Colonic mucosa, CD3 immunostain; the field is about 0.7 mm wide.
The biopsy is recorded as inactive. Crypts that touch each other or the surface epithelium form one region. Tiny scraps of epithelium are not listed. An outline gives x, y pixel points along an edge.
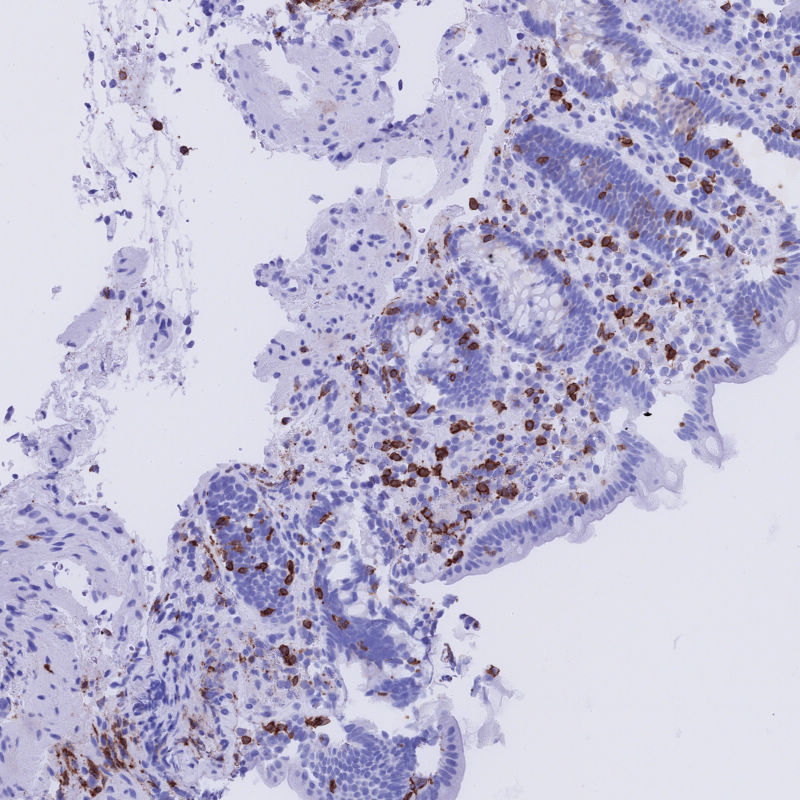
Epithelium:
(513, 0) (524, 29) (551, 42) (551, 55) (560, 75) (579, 96) (607, 106) (617, 121) (707, 166) (774, 215) (776, 256) (770, 275) (732, 287) (731, 277) (739, 268) (739, 257) (712, 222) (673, 201) (613, 151) (544, 125) (521, 132) (512, 145) (514, 153) (570, 203) (604, 218) (634, 242) (670, 262) (696, 296) (710, 297) (725, 311) (734, 340) (713, 360) (703, 361) (695, 368) (684, 396) (689, 408) (675, 431) (681, 441) (690, 444) (695, 458) (721, 467) (732, 456) (734, 446) (716, 422) (716, 386) (748, 383) (768, 375) (799, 342) (799, 229) (796, 213) (787, 211) (781, 199) (753, 180) (752, 170) (734, 142) (726, 137) (712, 139) (704, 132) (710, 124) (736, 128) (737, 138) (749, 131) (762, 143) (765, 153) (778, 152) (798, 161) (799, 143) (770, 131) (749, 113) (670, 68) (660, 78) (652, 78) (646, 71) (657, 53) (635, 32) (619, 0) (579, 0) (578, 4) (575, 0)
(634, 0) (643, 19) (664, 38) (714, 54) (735, 48) (737, 22) (752, 8) (752, 0) (737, 0) (725, 16) (718, 16) (694, 0)
(792, 0) (780, 11) (776, 20) (776, 26) (784, 32) (799, 34) (799, 0)
(447, 236) (450, 260) (501, 337) (554, 365) (584, 359) (597, 334) (597, 308) (546, 250) (475, 221)
(389, 304) (375, 323) (373, 339) (399, 411) (412, 418) (484, 412) (496, 392) (497, 376) (482, 344) (433, 299)
(636, 364) (610, 353) (595, 354) (587, 364) (590, 404) (597, 417) (606, 421) (620, 408) (628, 411) (616, 437) (610, 474) (588, 491) (563, 491) (516, 517) (495, 522) (436, 574) (437, 581) (448, 586) (466, 577) (488, 574) (557, 538) (580, 542) (595, 522) (627, 498) (641, 499) (668, 485) (666, 460) (634, 423) (639, 416) (648, 415) (657, 401) (652, 384)
(221, 475) (209, 484) (204, 501) (221, 558) (243, 602) (263, 620) (285, 625) (294, 611) (295, 564) (259, 494) (234, 475)
(328, 493) (305, 518) (305, 528) (322, 552) (314, 586) (325, 627) (325, 658) (331, 666) (360, 664) (365, 675) (378, 680) (366, 695) (405, 709) (432, 691) (441, 638) (418, 636) (406, 619) (387, 613) (378, 595) (385, 581) (377, 570) (390, 568) (397, 557) (384, 517) (352, 494)
(467, 742) (450, 704) (440, 700) (412, 737) (390, 742) (355, 719) (341, 725) (342, 744) (323, 733) (304, 738) (295, 761) (279, 757) (258, 771) (269, 786) (285, 782) (301, 799) (456, 799); excluding (438, 745) (440, 747) (440, 758) (437, 763) (436, 771) (433, 774) (427, 774) (425, 772) (418, 771) (417, 769) (420, 765) (417, 760) (416, 751) (419, 748) (421, 749) (425, 746) (432, 747)
Epithelium makes up about 30% of the tissue, in 9 regions, 4 cut by the border.